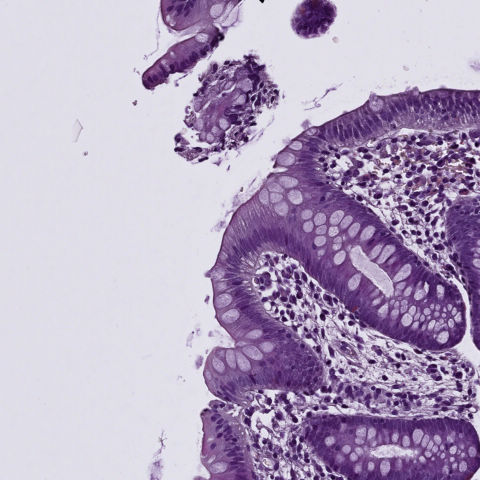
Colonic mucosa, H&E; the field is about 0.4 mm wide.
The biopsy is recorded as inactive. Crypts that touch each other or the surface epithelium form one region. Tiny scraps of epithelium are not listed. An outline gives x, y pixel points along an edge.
Epithelium:
246,0 161,0 160,13 164,23 186,37 143,74 143,86 153,90 167,83 173,75 185,74 208,56 226,33 224,20
253,56 210,70 199,79 201,86 193,95 193,127 201,141 213,146 223,143 241,123 262,79
479,90 412,89 374,95 358,108 308,127 276,155 275,170 234,212 208,273 215,317 232,344 215,348 203,369 213,398 201,414 206,475 195,479 255,479 248,440 235,414 249,393 315,393 324,383 325,371 315,354 265,310 252,275 265,252 297,260 359,320 396,341 438,353 456,346 470,328 479,350 479,203 462,198 446,216 448,237 467,281 467,308 453,284 431,271 369,208 335,186 322,168 322,158 335,148 400,130 478,127
324,0 308,0 300,7 293,21 299,33 305,36 315,36 324,33 332,24 336,13 333,6
304,426 315,455 348,479 471,479 479,469 479,436 464,419 321,414
Epithelium makes up about 60% of the tissue, in 5 regions, 4 cut by the border.